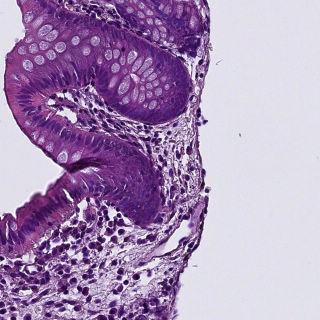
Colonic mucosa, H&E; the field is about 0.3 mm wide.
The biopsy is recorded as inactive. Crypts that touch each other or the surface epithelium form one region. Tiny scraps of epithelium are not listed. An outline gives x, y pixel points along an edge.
Epithelium:
16,0 24,36 6,56 6,102 22,132 62,174 14,215 0,216 0,255 30,251 86,199 106,201 134,224 151,225 163,199 153,163 115,136 78,128 50,101 60,91 93,86 132,120 157,125 175,119 193,85 167,48 186,53 198,46 207,26 197,0 100,0 139,36 51,0
Epithelium makes up about 50% of the tissue, in 1 region, 1 cut by the border.